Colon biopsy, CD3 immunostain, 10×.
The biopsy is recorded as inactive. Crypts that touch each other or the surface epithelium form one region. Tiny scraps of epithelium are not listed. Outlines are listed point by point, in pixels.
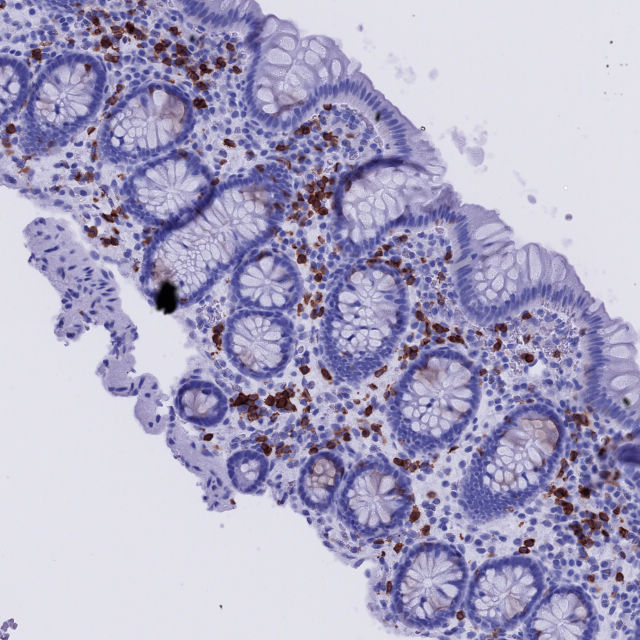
Epithelium:
94,57 62,55 32,82 24,63 0,56 0,128 26,107 21,146 29,159 61,150 97,113 107,74
48,8 54,12 66,13 81,8 92,0 45,0
186,94 165,83 129,92 103,121 99,146 113,163 136,162 180,145 195,125 195,110
173,0 211,30 244,37 250,63 243,100 265,127 288,130 325,103 346,103 378,127 392,154 342,174 333,189 331,235 344,256 364,254 398,230 443,227 454,244 455,285 471,321 485,326 545,306 575,323 584,349 580,398 590,412 629,432 617,457 639,491 637,335 610,316 568,259 533,242 517,248 513,230 496,212 464,203 442,180 447,169 422,130 358,67 350,69 351,60 333,39 302,37 292,22 264,14 254,0
139,167 122,193 133,217 156,229 143,257 142,292 159,306 186,307 232,270 230,296 238,307 220,330 228,358 256,380 279,374 295,332 283,312 300,301 304,284 287,257 259,248 280,227 292,198 286,166 260,163 217,181 197,156 177,150; excluding 179,163 182,163 186,168 185,176 186,177 193,178 199,181 199,184 197,188 191,192 175,188 175,185 177,182 177,177 175,174 175,171 176,170 176,166
185,383 175,397 175,405 184,420 210,429 224,419 227,413 227,398 219,388 203,380
377,262 349,266 338,275 321,325 327,363 352,385 391,359 408,327 408,289 395,271
461,352 426,352 390,391 387,420 405,449 430,452 458,439 476,415 482,378 477,366
245,449 230,457 227,461 226,473 232,486 241,493 250,495 265,483 269,475 269,462 259,452
300,471 297,492 303,503 319,512 337,505 342,520 362,537 401,526 413,505 409,479 385,460 364,460 348,472 338,456 319,451
554,410 525,404 493,430 475,455 459,500 473,523 502,520 553,478 568,436
397,568 391,610 418,630 447,626 468,588 466,612 484,630 510,630 524,623 528,639 596,639 598,613 588,595 576,586 547,589 541,567 529,557 485,563 468,584 465,560 453,547 423,542
Epithelium makes up about 45% of the tissue, in 12 regions, 4 cut by the border.